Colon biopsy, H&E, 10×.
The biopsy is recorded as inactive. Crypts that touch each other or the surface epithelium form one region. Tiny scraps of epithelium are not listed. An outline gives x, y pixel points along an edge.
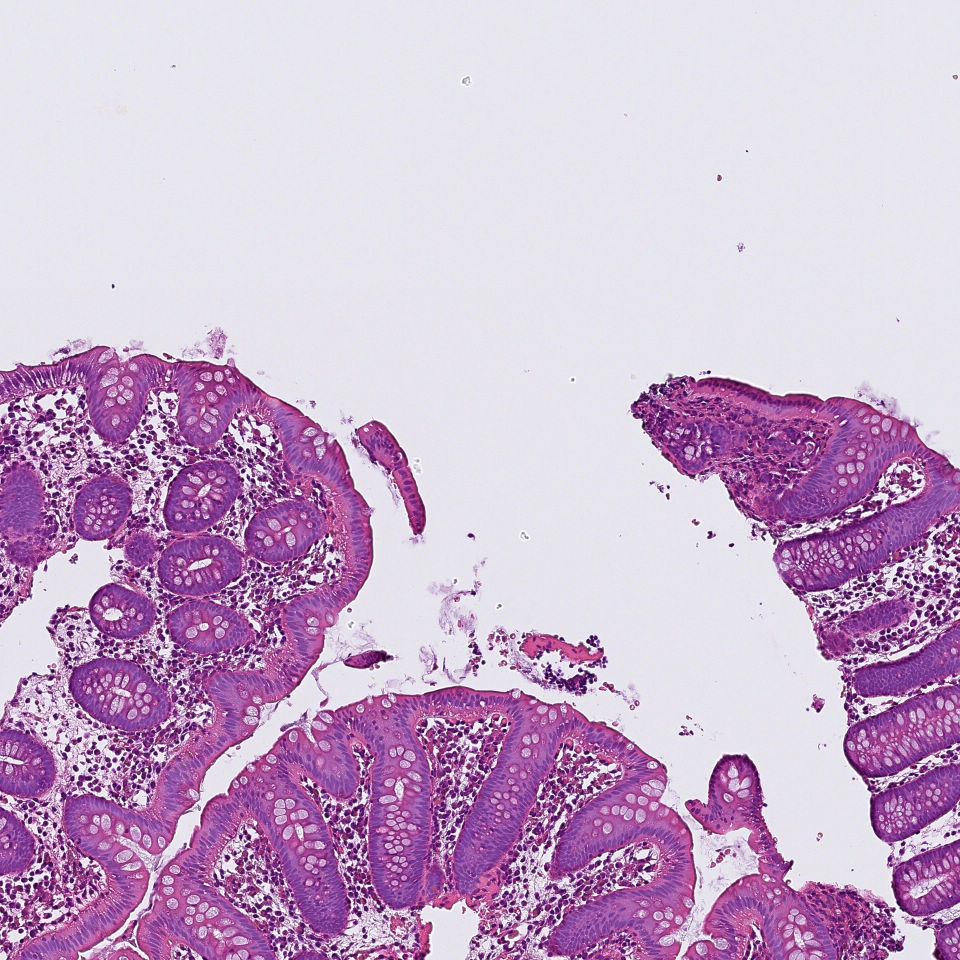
Epithelium:
(0, 372) (0, 405) (27, 394) (44, 398) (59, 389) (82, 388) (97, 434) (113, 444) (125, 441) (138, 426) (154, 391) (177, 394) (178, 428) (198, 447) (218, 441) (236, 414) (252, 414) (274, 430) (293, 468) (330, 491) (344, 543) (339, 577) (296, 597) (285, 609) (287, 645) (272, 649) (270, 664) (256, 671) (222, 668) (209, 678) (214, 721) (165, 769) (149, 809) (127, 809) (92, 793) (65, 805) (64, 830) (80, 852) (102, 867) (106, 888) (69, 924) (26, 945) (14, 959) (172, 959) (180, 947) (204, 959) (278, 959) (258, 927) (213, 883) (221, 854) (250, 824) (274, 849) (304, 919) (321, 934) (340, 934) (351, 906) (331, 834) (300, 775) (337, 798) (351, 796) (361, 778) (355, 744) (364, 745) (371, 757) (367, 858) (377, 893) (396, 910) (422, 897) (433, 900) (444, 877) (441, 870) (428, 868) (434, 784) (418, 726) (429, 718) (503, 716) (508, 730) (455, 844) (452, 872) (458, 894) (470, 900) (482, 893) (486, 877) (521, 836) (560, 750) (579, 743) (615, 760) (623, 773) (559, 831) (551, 874) (564, 877) (634, 844) (655, 846) (660, 867) (643, 887) (612, 891) (571, 909) (549, 939) (551, 954) (569, 957) (628, 932) (639, 942) (638, 959) (740, 959) (747, 931) (755, 925) (773, 959) (841, 959) (826, 908) (785, 878) (790, 865) (762, 815) (761, 779) (746, 756) (724, 756) (711, 774) (707, 800) (687, 807) (709, 832) (747, 829) (757, 871) (719, 897) (704, 921) (704, 937) (681, 954) (678, 934) (692, 912) (697, 871) (691, 830) (661, 801) (668, 782) (665, 767) (617, 730) (568, 705) (546, 703) (518, 689) (467, 686) (366, 697) (320, 712) (309, 728) (286, 732) (226, 792) (207, 803) (188, 846) (159, 873) (152, 908) (133, 944) (83, 959) (123, 926) (146, 895) (151, 873) (137, 851) (156, 856) (169, 846) (207, 771) (252, 737) (265, 708) (287, 697) (319, 659) (328, 630) (369, 577) (372, 512) (339, 444) (297, 408) (259, 388) (232, 360) (166, 361) (151, 354) (123, 360) (98, 346) (52, 363) (19, 364)
(696, 384) (704, 393) (758, 412) (821, 421) (828, 426) (827, 444) (804, 478) (790, 489) (775, 490) (758, 500) (760, 514) (768, 519) (807, 523) (838, 515) (856, 505) (901, 460) (911, 460) (923, 472) (924, 488) (917, 496) (835, 530) (780, 544) (773, 556) (784, 582) (800, 593) (832, 590) (874, 572) (901, 551) (915, 547) (940, 519) (959, 514) (959, 469) (930, 448) (904, 419) (843, 396) (777, 395) (720, 377) (704, 378)
(17, 466) (7, 477) (0, 495) (0, 537) (7, 543) (10, 558) (27, 567) (43, 562) (51, 554) (50, 544) (57, 527) (42, 524) (46, 500) (40, 478) (31, 469)
(114, 475) (95, 478) (77, 495) (73, 507) (73, 522) (79, 535) (88, 541) (112, 538) (130, 514) (132, 491)
(237, 471) (220, 460) (208, 460) (182, 469) (170, 485) (163, 508) (163, 517) (169, 528) (189, 534) (218, 522) (242, 489)
(329, 524) (312, 503) (284, 501) (263, 509) (251, 520) (244, 542) (249, 553) (263, 562) (285, 562) (305, 554) (323, 537)
(357, 431) (355, 445) (364, 450) (369, 459) (380, 465) (393, 479) (403, 499) (412, 530) (416, 534) (422, 533) (427, 521) (426, 508) (406, 454) (391, 432) (382, 424) (372, 422)
(654, 430) (655, 437) (675, 466) (690, 473) (705, 469) (711, 463) (728, 456) (736, 449) (741, 438) (739, 430) (732, 424) (710, 418) (688, 418) (671, 410) (660, 415)
(93, 596) (89, 603) (89, 615) (95, 626) (106, 636) (133, 640) (146, 634) (154, 624) (155, 606) (137, 590) (108, 584)
(146, 532) (133, 537) (125, 550) (128, 560) (140, 566) (150, 562) (156, 551) (153, 538)
(242, 555) (221, 536) (187, 538) (174, 542) (162, 553) (157, 574) (166, 589) (179, 595) (213, 594) (240, 575)
(167, 621) (169, 636) (175, 643) (204, 656) (240, 647) (252, 632) (243, 615) (210, 601) (190, 601) (176, 609)
(911, 606) (902, 599) (892, 599) (871, 605) (849, 616) (839, 626) (836, 633) (830, 634) (826, 638) (826, 642) (831, 646) (838, 646) (848, 637) (857, 637) (899, 625) (910, 616)
(959, 621) (917, 652) (862, 668) (854, 679) (857, 691) (869, 698) (892, 697) (959, 673)
(0, 729) (0, 790) (24, 799) (44, 797) (54, 785) (58, 772) (54, 755) (40, 739) (25, 731)
(71, 674) (69, 690) (75, 701) (108, 726) (133, 733) (163, 722) (171, 712) (167, 691) (132, 661) (96, 658)
(392, 657) (381, 650) (368, 650) (360, 654) (349, 656) (344, 663) (353, 668) (363, 669) (373, 663) (385, 661) (387, 659) (391, 659)
(959, 682) (853, 725) (843, 742) (850, 765) (868, 779) (890, 777) (959, 744)
(959, 763) (938, 767) (875, 795) (870, 802) (870, 822) (878, 838) (889, 844) (905, 840) (953, 809) (959, 801)
(0, 807) (0, 875) (8, 876) (30, 867) (36, 843) (25, 825) (13, 813)
(959, 839) (917, 855) (894, 870) (894, 897) (903, 911) (926, 917) (959, 903)
(959, 917) (947, 924) (938, 933) (935, 944) (938, 959) (959, 959)
Epithelium makes up about 55% of the tissue, in 22 regions, 10 cut by the border.